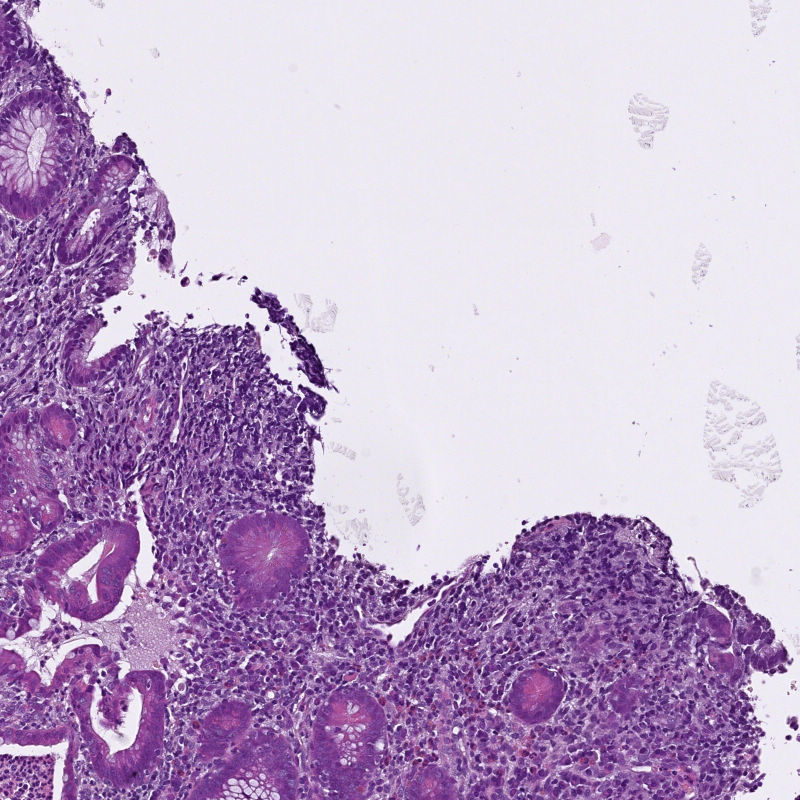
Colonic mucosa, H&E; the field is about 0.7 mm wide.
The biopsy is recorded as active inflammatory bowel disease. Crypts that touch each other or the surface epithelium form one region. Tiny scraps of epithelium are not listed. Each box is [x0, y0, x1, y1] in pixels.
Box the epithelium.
[0, 88, 79, 220]
[0, 0, 41, 91]
[56, 132, 141, 265]
[95, 246, 136, 301]
[60, 314, 127, 386]
[0, 404, 78, 556]
[0, 519, 141, 642]
[219, 513, 311, 609]
[688, 600, 788, 682]
[0, 644, 168, 799]
[187, 700, 299, 799]
[310, 688, 386, 799]
[406, 765, 457, 799]
[509, 667, 565, 725]
[612, 676, 649, 714]
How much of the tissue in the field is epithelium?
About 25%.